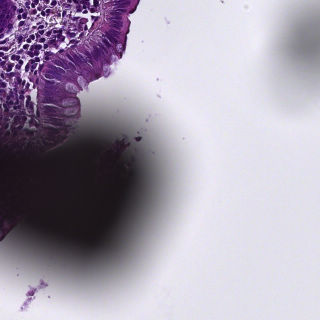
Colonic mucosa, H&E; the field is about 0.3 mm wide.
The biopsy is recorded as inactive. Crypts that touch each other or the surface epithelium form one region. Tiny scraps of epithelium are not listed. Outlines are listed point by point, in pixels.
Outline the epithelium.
12,0 0,0 0,36 8,32 14,23 16,8
140,0 101,0 101,18 89,35 57,53 42,69 37,107 43,134 53,145 76,132 82,116 81,93 123,55 130,17
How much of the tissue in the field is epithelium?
About 20%.